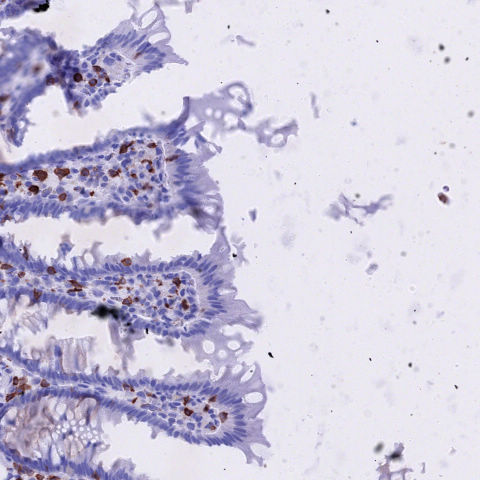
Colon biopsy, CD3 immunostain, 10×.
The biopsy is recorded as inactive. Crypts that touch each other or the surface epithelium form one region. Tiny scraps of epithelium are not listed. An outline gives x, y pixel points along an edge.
Epithelium:
247,89 235,96 225,86 217,94 186,98 180,114 167,122 146,114 146,125 113,128 97,135 90,144 55,148 20,161 8,161 0,149 0,177 15,177 93,153 130,136 160,139 165,143 175,198 172,205 157,209 114,201 89,205 45,198 2,200 0,227 31,217 59,220 65,213 79,225 96,222 104,226 112,218 125,217 137,227 157,222 152,233 160,239 171,230 174,219 187,215 193,219 195,230 216,233 208,253 195,249 169,261 152,259 148,250 132,256 120,252 103,255 95,242 73,255 70,267 64,262 74,244 67,233 61,237 57,256 48,262 46,256 32,251 27,241 17,244 14,233 0,233 0,259 28,272 84,281 108,275 185,270 195,278 200,300 198,320 186,330 172,330 113,306 34,288 1,289 0,354 49,380 113,390 146,388 169,395 198,395 220,409 223,421 218,434 196,435 92,391 44,388 19,393 0,407 0,452 22,468 90,479 156,479 137,474 135,465 127,459 118,458 109,468 97,459 110,446 103,440 102,424 111,422 115,426 123,416 136,425 145,423 153,439 163,433 190,445 233,447 249,460 255,457 252,446 265,442 264,420 258,416 267,402 261,369 256,363 251,369 238,360 253,345 239,332 224,332 225,326 234,325 257,331 262,319 236,297 236,267 223,224 223,199 204,165 215,155 216,144 201,133 204,125 211,123 214,138 228,130 226,114 238,119 248,115 252,101; excluding 128,365 135,358 134,342 152,333 160,345 173,347 179,340 185,352 192,351 197,362 207,360 212,368 203,371 197,369 191,373 175,376 174,370 171,369 161,378 157,378 146,368 142,368 132,375 128,370; excluding 14,339 19,335 20,329 27,328 34,335 42,330 46,330 49,327 49,322 54,320 62,312 66,315 80,316 86,312 89,317 107,323 109,335 115,352 120,359 120,364 117,367 110,366 102,373 100,365 87,358 95,351 96,346 95,339 91,337 78,339 56,339 51,337 42,346 32,346 28,349 24,342 19,339 15,342
0,8 0,90 16,80 35,54 42,53 48,48 67,57 85,57 118,50 135,65 131,73 132,79 142,73 149,74 159,70 166,63 188,65 188,61 177,54 169,44 171,33 166,25 166,16 158,6 126,20 100,37 93,45 84,44 81,51 66,48 57,42 54,31 43,33 36,27 18,30 13,26 1,26 3,20 17,19 26,12 33,14 47,12 51,7 51,0 18,0
50,79 43,79 27,86 12,103 10,108 11,114 6,127 6,138 14,147 18,148 23,144 28,127 32,125 32,122 27,116 30,111 28,105 31,104 35,98 46,94 47,90 52,86
Epithelium makes up about 60% of the tissue, in 3 regions, 2 cut by the border.